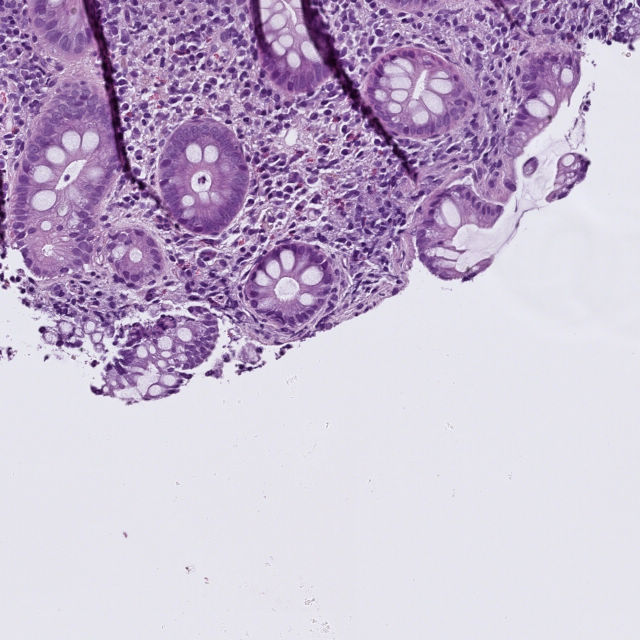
Colonic mucosa, H&E; the field is about 0.6 mm wide.
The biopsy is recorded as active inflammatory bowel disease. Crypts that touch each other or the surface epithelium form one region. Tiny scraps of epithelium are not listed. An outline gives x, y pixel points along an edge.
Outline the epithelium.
(63, 81) (15, 177) (10, 237) (30, 272) (46, 280) (109, 266) (135, 284) (151, 282) (164, 270) (156, 240) (136, 227) (99, 225) (127, 158) (120, 114) (90, 81)
(29, 0) (32, 24) (50, 54) (73, 62) (87, 58) (99, 47) (105, 33) (103, 0)
(181, 126) (168, 141) (159, 164) (159, 186) (177, 222) (194, 233) (211, 235) (227, 227) (240, 211) (250, 171) (229, 129) (213, 120)
(249, 0) (261, 66) (279, 89) (288, 94) (312, 91) (338, 69) (334, 39) (312, 0)
(371, 71) (365, 90) (369, 106) (403, 136) (420, 139) (450, 130) (476, 102) (455, 64) (426, 49) (398, 49)
(379, 0) (392, 8) (405, 11) (434, 10) (465, 0)
(575, 53) (550, 49) (531, 54) (525, 60) (519, 82) (521, 101) (503, 141) (507, 163) (514, 163) (552, 122) (561, 104) (571, 98) (582, 74) (581, 61)
(639, 0) (624, 8) (616, 19) (614, 37) (628, 45) (639, 39)
(287, 242) (257, 260) (246, 282) (246, 299) (254, 312) (275, 325) (297, 327) (326, 303) (335, 276) (324, 253) (311, 245)
(465, 184) (445, 188) (424, 204) (421, 218) (413, 228) (420, 261) (432, 274) (445, 281) (461, 278) (464, 274) (458, 268) (458, 256) (462, 251) (453, 244) (458, 231) (464, 226) (490, 228) (504, 211) (501, 205) (485, 200)
(582, 155) (570, 151) (558, 160) (556, 164) (556, 188) (553, 193) (555, 198) (567, 196) (585, 178) (588, 170) (588, 161)
(37, 330) (41, 340) (58, 352) (82, 349) (85, 338) (100, 350) (104, 339) (112, 338) (120, 348) (118, 356) (104, 369) (103, 384) (91, 386) (91, 392) (116, 398) (121, 391) (134, 390) (145, 401) (177, 394) (195, 375) (193, 370) (211, 356) (220, 337) (215, 314) (204, 306) (189, 307) (184, 314) (165, 316) (153, 325) (124, 325) (118, 307) (53, 297) (47, 300) (53, 324)
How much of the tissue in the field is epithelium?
About 40%.